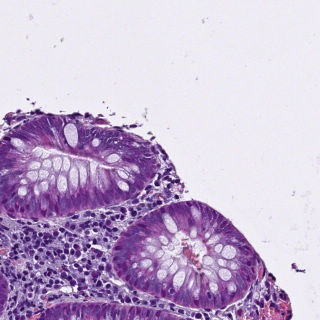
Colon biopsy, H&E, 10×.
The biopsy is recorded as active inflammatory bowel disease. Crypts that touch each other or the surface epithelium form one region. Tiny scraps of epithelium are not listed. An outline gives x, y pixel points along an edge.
Epithelium makes up about 55% of the tissue, in 3 regions, 2 cut by the border.
Epithelium:
(0, 209) (49, 220) (130, 199) (157, 170) (154, 147) (69, 115) (35, 118) (0, 142)
(121, 236) (112, 253) (117, 275) (132, 288) (192, 308) (214, 310) (242, 298) (260, 269) (259, 256) (242, 232) (196, 200) (154, 211)
(37, 319) (185, 319) (148, 307) (97, 302) (66, 302) (52, 307)